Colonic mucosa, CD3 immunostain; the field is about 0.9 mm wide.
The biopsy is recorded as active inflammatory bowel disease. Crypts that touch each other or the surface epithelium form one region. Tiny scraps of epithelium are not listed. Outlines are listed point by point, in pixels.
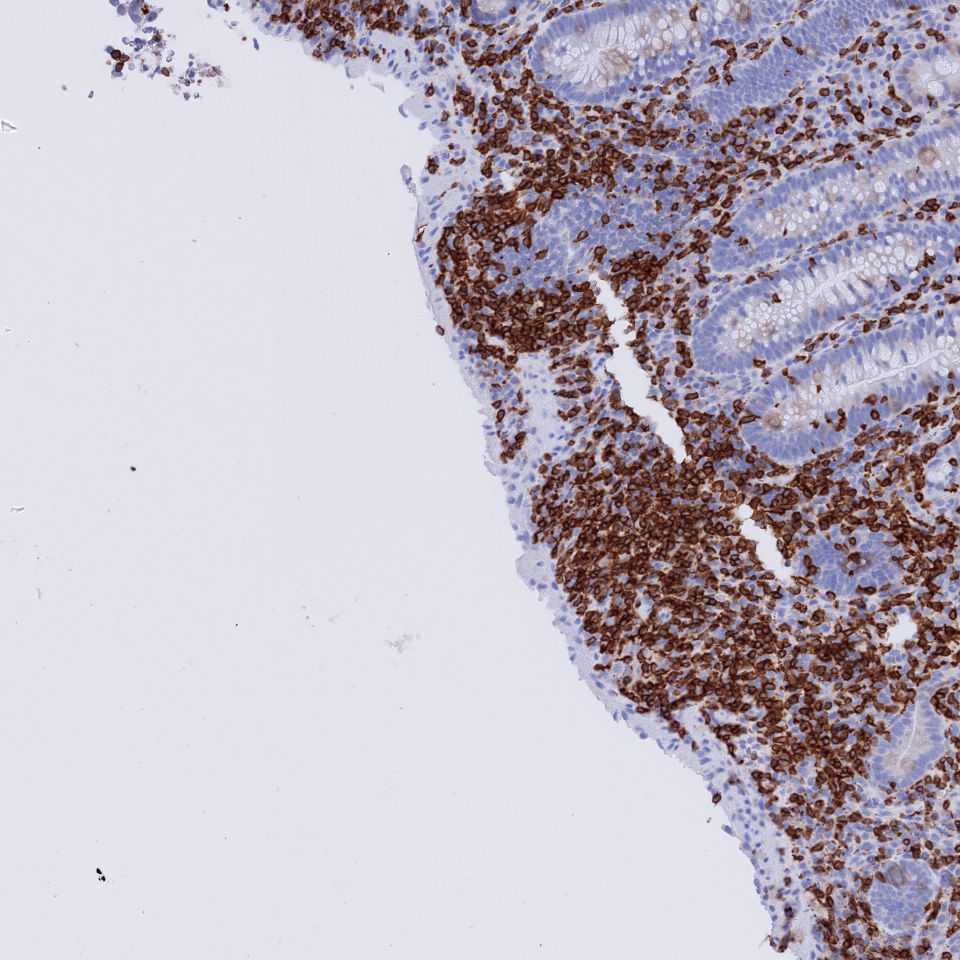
Epithelium:
(470, 13) (477, 21) (497, 23) (517, 12) (528, 0) (467, 0)
(530, 67) (539, 87) (566, 103) (616, 104) (686, 70) (722, 40) (772, 25) (798, 0) (611, 1) (550, 23)
(959, 0) (832, 0) (789, 27) (768, 51) (725, 73) (700, 95) (701, 116) (725, 125) (757, 106) (777, 103) (863, 34) (894, 16) (959, 5)
(959, 117) (860, 150) (839, 163) (787, 174) (747, 203) (712, 241) (712, 268) (721, 274) (746, 272) (938, 194) (959, 193)
(959, 40) (918, 47) (902, 61) (894, 82) (902, 99) (912, 108) (935, 111) (945, 105) (959, 104)
(959, 227) (899, 224) (861, 232) (733, 293) (697, 330) (699, 368) (729, 374) (775, 362) (855, 312) (885, 305) (959, 257)
(959, 306) (791, 365) (740, 407) (742, 438) (760, 456) (794, 465) (908, 407) (958, 394)
(792, 572) (802, 585) (820, 595) (873, 597) (897, 583) (912, 565) (913, 556) (887, 533) (835, 528) (802, 547) (792, 563)
(959, 661) (931, 676) (886, 734) (871, 763) (871, 776) (879, 788) (899, 791) (916, 785) (940, 756) (946, 718) (935, 712) (931, 698) (959, 678)
(912, 861) (893, 863) (871, 882) (871, 916) (890, 929) (915, 925) (932, 897) (931, 877) (923, 866)
Epithelium makes up about 25% of the tissue, in 10 regions, 8 cut by the border.